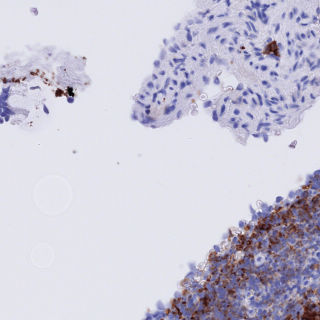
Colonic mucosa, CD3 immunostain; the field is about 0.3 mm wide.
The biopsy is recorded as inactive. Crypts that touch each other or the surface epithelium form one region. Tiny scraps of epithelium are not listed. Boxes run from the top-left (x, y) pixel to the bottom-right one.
Epithelium:
(0, 84) to (27, 125)
Epithelium makes up under 5% of the tissue, in 1 region, 1 cut by the border.